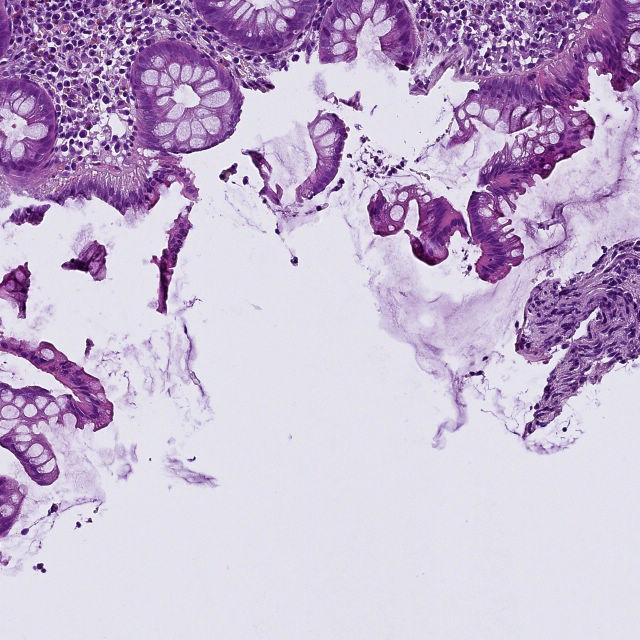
Colonic mucosa, H&E; the field is about 0.6 mm wide.
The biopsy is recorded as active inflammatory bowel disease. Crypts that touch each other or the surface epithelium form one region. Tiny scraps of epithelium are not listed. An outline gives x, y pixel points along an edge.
Epithelium:
(2, 79) (0, 170) (12, 185) (33, 189) (50, 169) (57, 116) (50, 98) (37, 85) (19, 78)
(165, 40) (147, 48) (132, 69) (137, 101) (136, 166) (123, 174) (98, 172) (77, 177) (52, 197) (61, 206) (68, 200) (95, 197) (122, 214) (139, 216) (150, 211) (173, 183) (181, 186) (182, 195) (190, 200) (186, 213) (181, 211) (173, 220) (168, 247) (159, 259) (154, 255) (151, 260) (160, 271) (160, 312) (166, 309) (173, 267) (193, 226) (188, 215) (198, 200) (195, 177) (180, 165) (182, 156) (209, 150) (235, 132) (244, 103) (240, 85) (262, 92) (274, 88) (263, 77) (236, 82) (210, 57) (181, 42)
(203, 17) (230, 40) (256, 51) (278, 52) (304, 28) (318, 0) (276, 0) (262, 8) (249, 0) (195, 0)
(334, 113) (322, 113) (308, 126) (317, 155) (316, 165) (296, 188) (295, 200) (297, 202) (310, 199) (322, 191) (338, 170) (348, 131) (343, 121)
(330, 9) (319, 36) (319, 56) (325, 64) (353, 61) (367, 24) (389, 25) (379, 42) (396, 68) (404, 71) (419, 59) (413, 21) (402, 0) (339, 0)
(639, 0) (606, 0) (596, 24) (559, 59) (537, 72) (487, 78) (454, 110) (458, 130) (447, 148) (469, 141) (479, 124) (491, 130) (502, 126) (513, 139) (488, 162) (467, 208) (480, 249) (476, 272) (488, 284) (503, 280) (526, 254) (505, 209) (514, 212) (538, 178) (546, 179) (594, 136) (592, 117) (579, 107) (590, 96) (589, 69) (609, 77) (620, 92) (639, 80)
(49, 205) (27, 206) (16, 210) (10, 216) (10, 219) (17, 224) (27, 222) (34, 226) (42, 222)
(105, 248) (95, 240) (86, 246) (76, 259) (72, 259) (62, 266) (68, 269) (82, 270) (90, 273) (95, 280) (101, 280) (106, 273)
(248, 151) (246, 153) (251, 157) (253, 163) (259, 170) (259, 173) (264, 180) (264, 186) (260, 190) (259, 194) (266, 194) (274, 203) (279, 205) (279, 199) (282, 190) (278, 185) (276, 185) (277, 191) (275, 193) (269, 186) (268, 181) (270, 177) (268, 174) (271, 172) (272, 168) (265, 159) (264, 153) (260, 153) (259, 149)
(379, 189) (366, 207) (374, 231) (384, 237) (397, 234) (403, 228) (409, 201) (415, 199) (419, 216) (416, 229) (420, 236) (416, 237) (407, 229) (404, 230) (409, 236) (412, 250) (418, 258) (432, 266) (444, 261) (450, 253) (451, 238) (456, 232) (465, 229) (466, 225) (461, 215) (446, 199) (435, 196) (424, 187) (409, 185) (393, 189) (391, 192) (395, 197) (392, 199) (384, 197)
(0, 331) (1, 351) (26, 359) (69, 390) (56, 396) (40, 386) (13, 387) (0, 382) (0, 426) (6, 422) (14, 423) (0, 437) (0, 443) (16, 457) (31, 479) (45, 487) (56, 481) (60, 470) (52, 445) (40, 426) (49, 426) (54, 421) (61, 427) (67, 417) (72, 417) (77, 429) (92, 426) (99, 430) (111, 422) (114, 408) (101, 381) (54, 345) (42, 341) (32, 346) (28, 341) (6, 336)
(27, 263) (6, 273) (0, 283) (0, 297) (10, 301) (13, 307) (17, 307) (19, 309) (18, 316) (21, 318) (25, 317) (25, 304) (31, 282)
(7, 475) (0, 475) (0, 559) (0, 542) (18, 521) (26, 499) (19, 483)
Epithelium makes up about 40% of the tissue, in 13 regions, 7 cut by the border.